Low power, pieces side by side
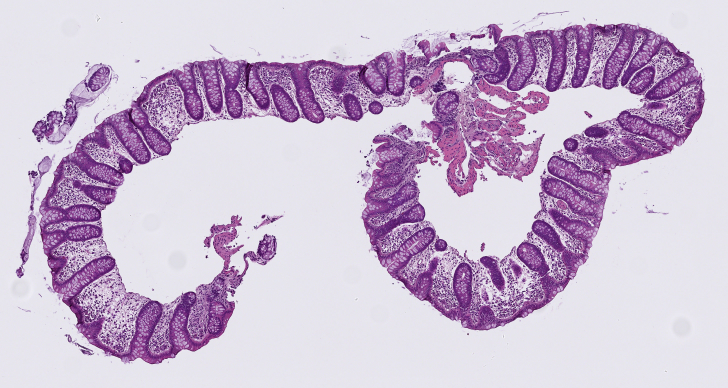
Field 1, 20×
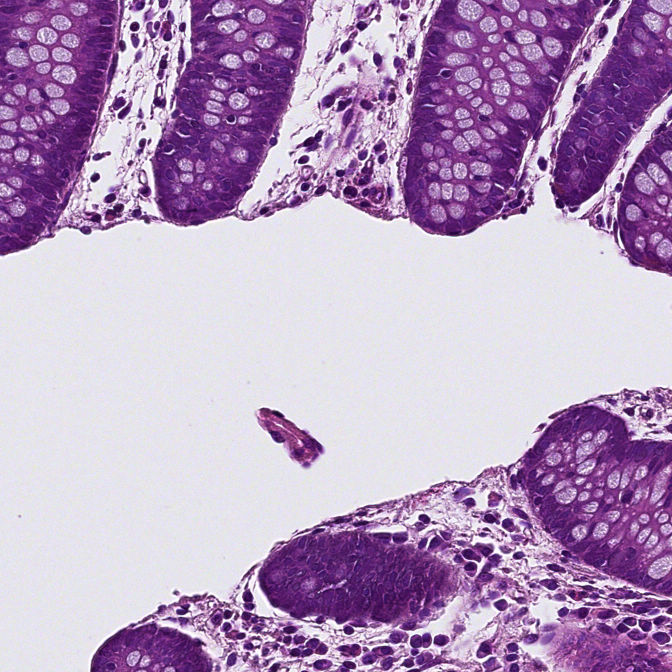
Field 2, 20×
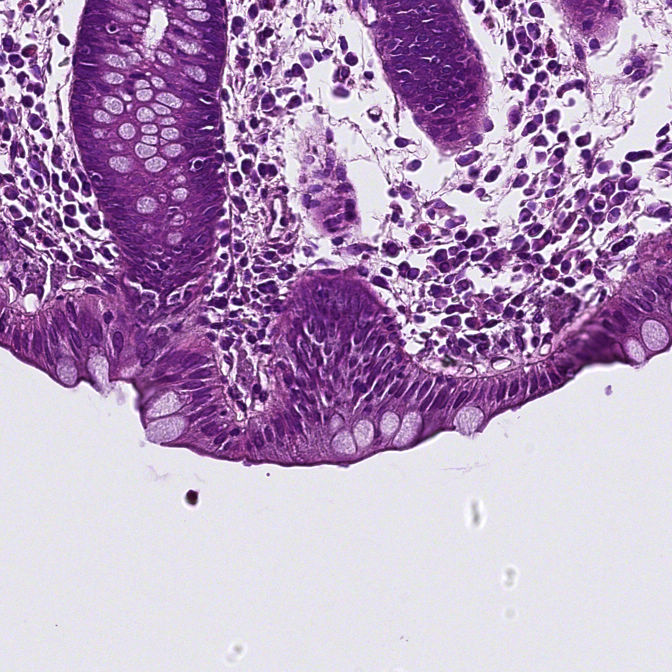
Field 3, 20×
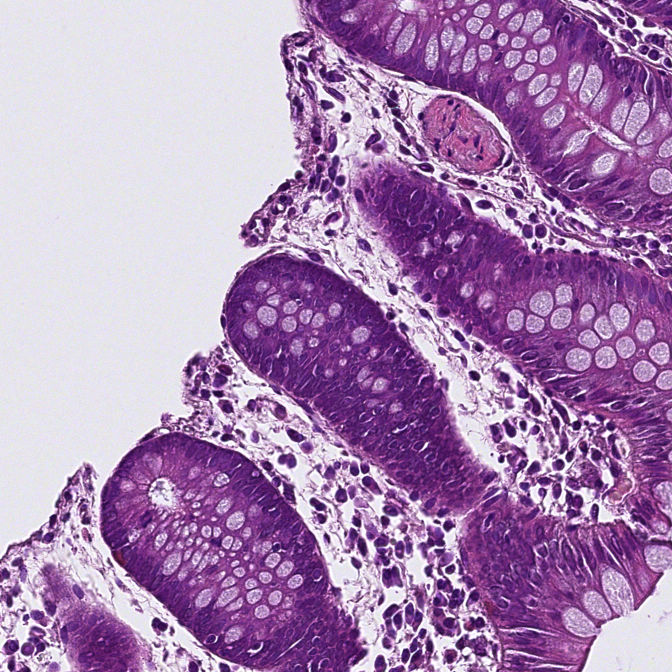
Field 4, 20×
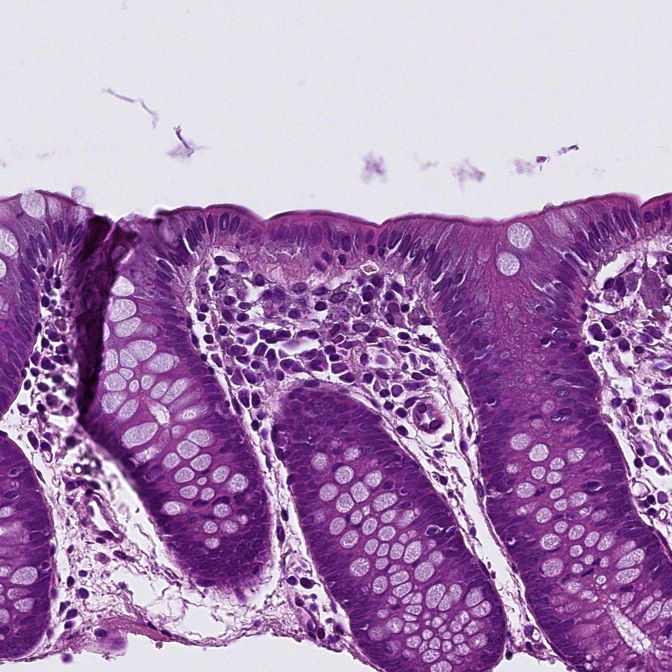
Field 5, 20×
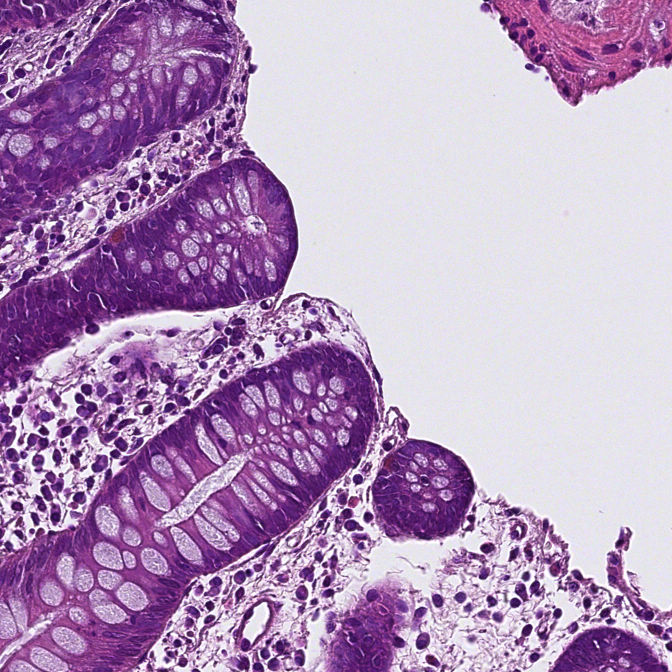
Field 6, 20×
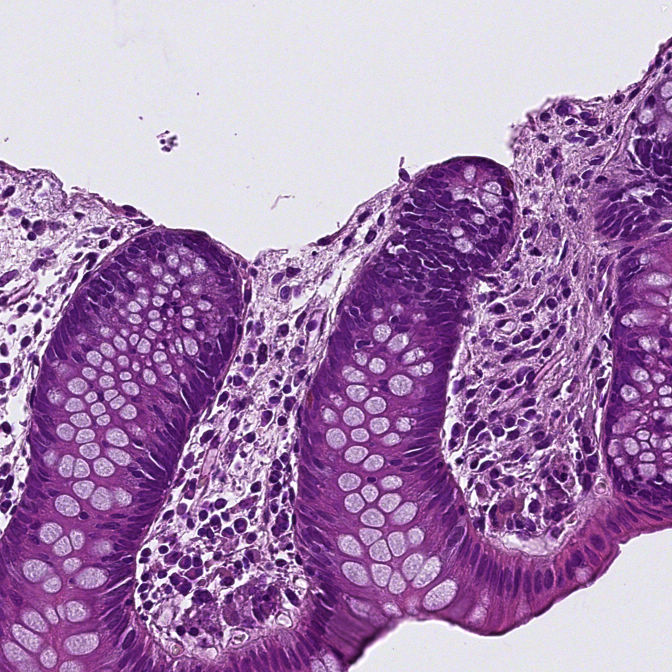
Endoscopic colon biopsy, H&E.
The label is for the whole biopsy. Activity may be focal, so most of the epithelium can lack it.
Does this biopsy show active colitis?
Colonic mucosa without active inflammation.